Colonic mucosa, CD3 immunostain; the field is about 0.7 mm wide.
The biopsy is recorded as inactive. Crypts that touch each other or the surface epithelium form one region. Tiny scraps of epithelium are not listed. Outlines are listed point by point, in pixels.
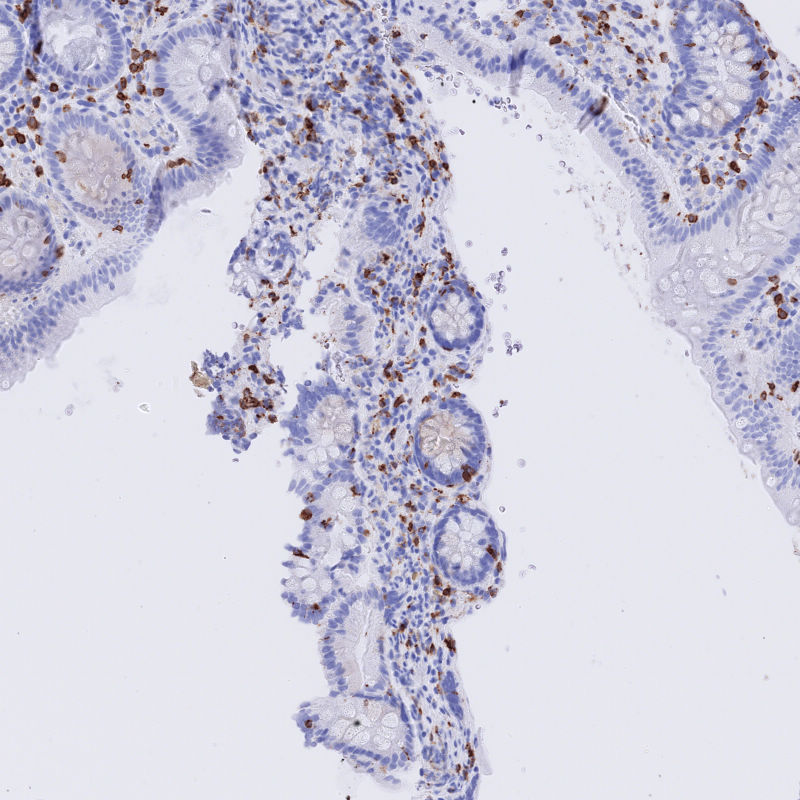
Epithelium:
0,5 0,91 18,78 25,58 22,31
232,2 217,3 168,31 150,55 152,94 180,128 185,156 153,171 113,125 68,107 47,125 41,155 57,192 110,240 46,295 0,321 0,390 22,382 41,358 52,360 80,317 127,295 130,272 159,224 180,204 210,194 243,159 239,125 219,99 223,93 235,98 247,76 244,29
33,0 30,37 34,53 47,68 89,90 102,89 118,78 125,67 126,43 106,7 97,0; excluding 47,38 48,27 57,26 62,22 65,23 70,33 76,31 79,27 84,25 90,25 95,29 96,32 90,38 83,36 71,40 68,44 63,47 63,52 61,55 58,55 55,52 53,41
428,8 413,28 445,61 498,88 506,85 513,97 529,75 529,89 579,133 587,130 630,193 634,230 653,280 652,309 690,344 738,452 761,464 764,487 786,522 799,529 799,448 787,423 787,400 799,394 799,315 756,375 736,344 738,323 799,259 799,95 773,115 757,151 715,208 685,215 662,169 608,97 536,45 495,48 449,13
680,0 669,32 682,79 665,102 663,118 681,143 718,139 763,102 767,62 775,54 750,18 726,1
17,192 0,200 0,293 5,297 39,289 63,259 47,207
281,231 260,231 252,238 246,236 231,255 227,273 232,276 235,288 250,300 260,302 273,278 284,271 288,260 296,258 292,241
369,204 363,211 358,229 362,238 370,245 382,250 399,246 402,243 400,228 383,206
328,376 304,384 280,423 289,432 282,454 295,468 288,490 304,504 301,543 285,547 291,556 282,566 290,576 281,580 280,596 292,617 321,629 318,650 329,686 325,697 301,704 295,724 307,747 321,744 360,768 392,773 417,761 415,727 389,664 388,632 403,596 388,585 355,583 372,533 369,487 356,470 361,404
326,281 319,287 311,302 310,313 312,315 328,313 333,317 330,326 336,335 336,360 339,364 353,371 371,367 373,365 370,351 373,348 371,315 353,296 346,284 334,280
465,280 455,280 440,291 425,315 432,337 448,351 472,348 485,326 484,307 472,284
459,396 444,397 430,405 416,421 412,437 415,460 427,478 448,487 471,483 482,468 488,449 482,416
459,503 435,527 432,558 447,578 463,587 471,587 487,579 500,552 500,535 486,512 469,503
Epithelium makes up about 50% of the tissue, in 13 regions, 6 cut by the border.